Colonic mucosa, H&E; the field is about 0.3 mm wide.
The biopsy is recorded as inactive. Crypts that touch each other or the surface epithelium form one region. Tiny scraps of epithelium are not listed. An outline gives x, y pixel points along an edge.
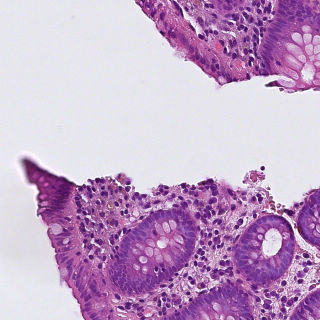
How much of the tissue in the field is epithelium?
About 50%.
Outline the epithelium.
135,0 177,52 219,82 239,82 252,74 279,76 302,90 319,91 319,13 311,0 276,0 253,71 238,69 200,41 167,0
27,165 25,173 37,189 38,211 59,275 84,319 131,319 116,311 110,294 147,294 171,280 191,259 198,227 188,211 176,207 152,212 125,235 103,271 95,268 81,253 71,183 32,162
319,189 305,201 294,225 280,215 269,213 258,218 242,233 232,256 239,273 247,281 267,287 284,277 298,249 298,234 319,250
255,314 249,293 228,282 202,292 169,314 149,319 254,319
319,289 309,294 299,304 290,319 319,319